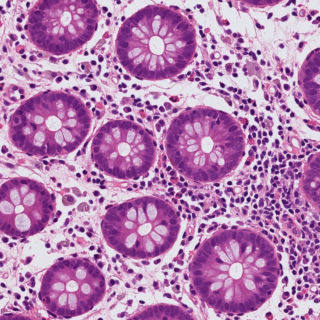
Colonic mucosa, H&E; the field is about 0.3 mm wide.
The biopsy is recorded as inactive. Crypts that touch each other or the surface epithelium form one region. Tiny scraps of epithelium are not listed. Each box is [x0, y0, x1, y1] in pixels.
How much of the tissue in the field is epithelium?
About 40%.
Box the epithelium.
[9, 91, 92, 157]
[28, 0, 100, 55]
[91, 120, 157, 180]
[116, 5, 197, 82]
[166, 106, 246, 183]
[299, 49, 319, 116]
[0, 177, 56, 240]
[101, 196, 181, 260]
[190, 229, 281, 315]
[301, 154, 319, 211]
[39, 258, 107, 319]
[128, 303, 195, 319]